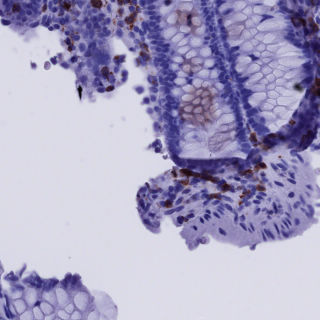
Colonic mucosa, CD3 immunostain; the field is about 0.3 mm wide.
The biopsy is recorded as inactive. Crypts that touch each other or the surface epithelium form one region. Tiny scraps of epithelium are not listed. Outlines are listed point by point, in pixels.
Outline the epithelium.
0,11 17,30 27,27 38,16 43,0 0,0
141,0 178,166 247,166 252,148 234,86 263,142 308,130 317,112 313,51 286,0
2,292 5,313 10,319 116,319 114,305 97,298 73,275 63,278 11,275
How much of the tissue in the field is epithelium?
About 50%.